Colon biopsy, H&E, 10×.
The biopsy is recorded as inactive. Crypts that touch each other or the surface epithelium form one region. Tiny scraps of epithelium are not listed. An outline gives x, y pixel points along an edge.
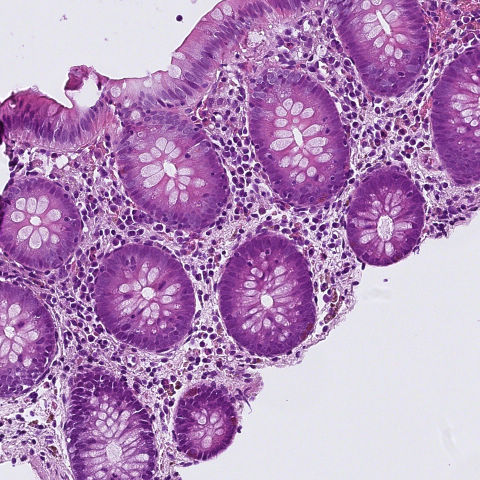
Epithelium makes up about 55% of the tissue, in 10 regions, 5 cut by the border.
Epithelium:
(430, 30) (417, 0) (224, 0) (197, 24) (169, 69) (120, 79) (97, 74) (100, 95) (89, 107) (65, 106) (30, 90) (0, 100) (0, 147) (27, 141) (75, 149) (116, 125) (121, 128) (115, 139) (118, 172) (127, 194) (165, 224) (198, 232) (220, 214) (230, 187) (213, 144) (182, 108) (207, 91) (216, 72) (248, 44) (252, 33) (327, 4) (364, 84) (390, 98) (403, 93) (421, 72)
(267, 65) (249, 86) (249, 134) (271, 187) (284, 200) (304, 207) (321, 204) (342, 188) (350, 174) (351, 149) (345, 128) (320, 83) (297, 69)
(479, 46) (449, 65) (431, 96) (434, 147) (450, 178) (464, 187) (479, 182)
(22, 179) (0, 195) (0, 246) (26, 267) (60, 266) (79, 242) (80, 214) (59, 185) (45, 178)
(124, 246) (99, 271) (94, 289) (98, 316) (126, 344) (151, 353) (170, 349) (190, 329) (197, 305) (193, 284) (164, 250) (149, 244)
(261, 235) (229, 259) (219, 283) (219, 308) (238, 344) (272, 357) (297, 348) (313, 331) (318, 313) (305, 257) (282, 236)
(393, 169) (380, 170) (368, 178) (354, 196) (345, 229) (357, 257) (375, 267) (386, 267) (407, 257) (419, 242) (425, 223) (425, 202) (419, 188)
(0, 282) (0, 398) (11, 399) (39, 381) (54, 357) (58, 332) (31, 291)
(77, 374) (69, 383) (64, 426) (74, 478) (152, 479) (159, 452) (147, 408) (122, 378) (104, 368)
(216, 384) (199, 384) (185, 392) (173, 418) (179, 449) (189, 458) (202, 462) (225, 451) (238, 429) (234, 400) (224, 387)